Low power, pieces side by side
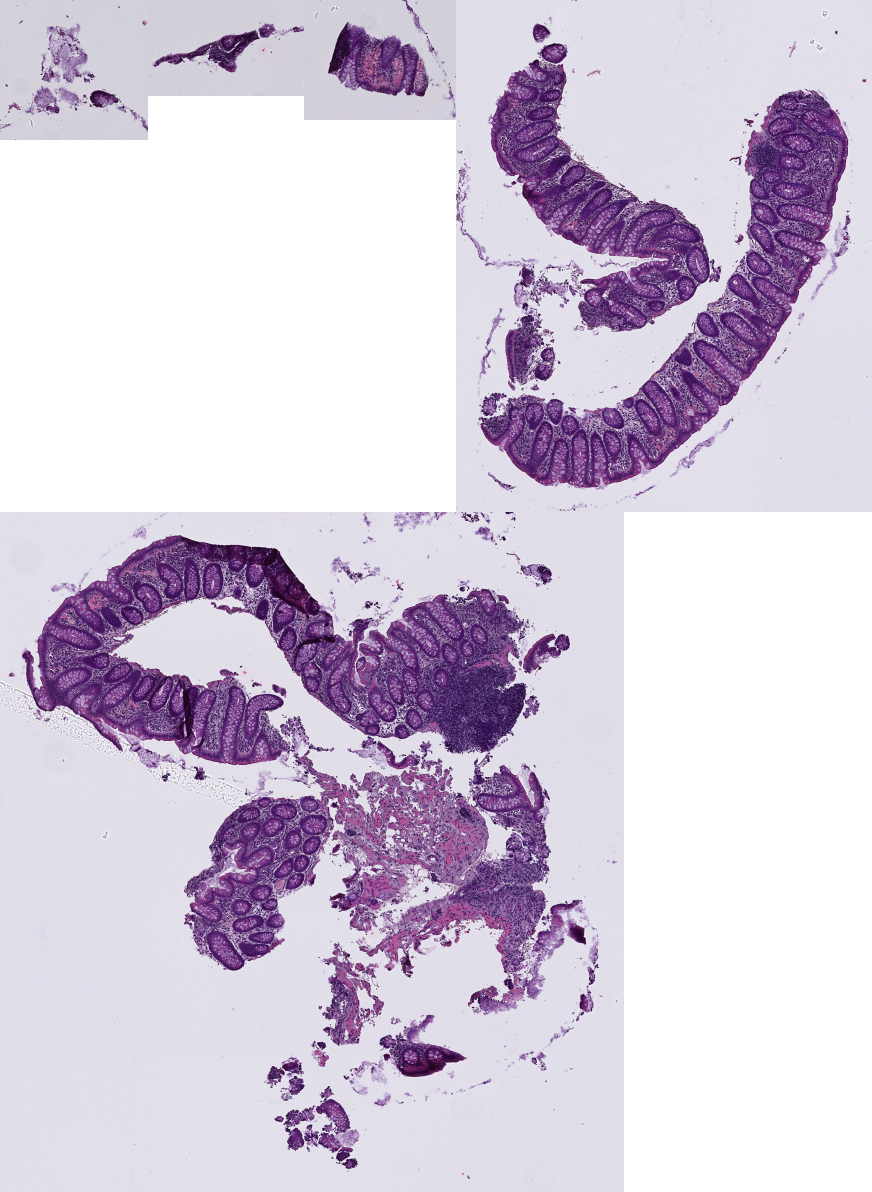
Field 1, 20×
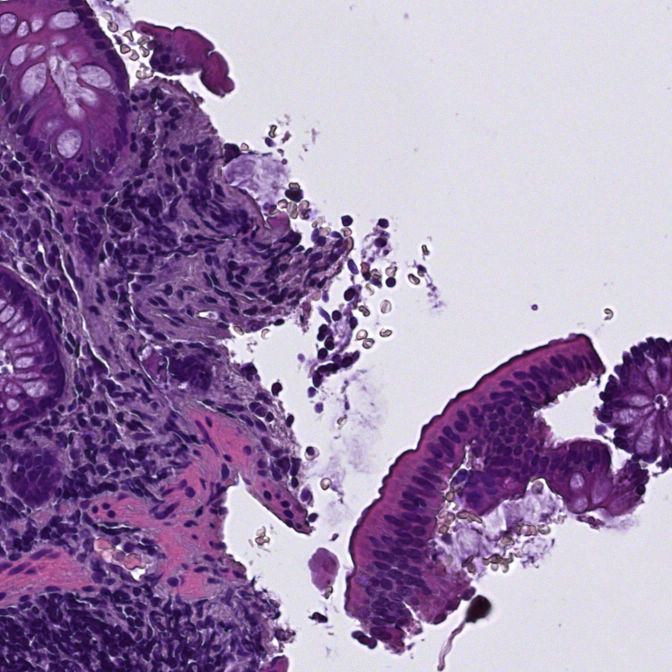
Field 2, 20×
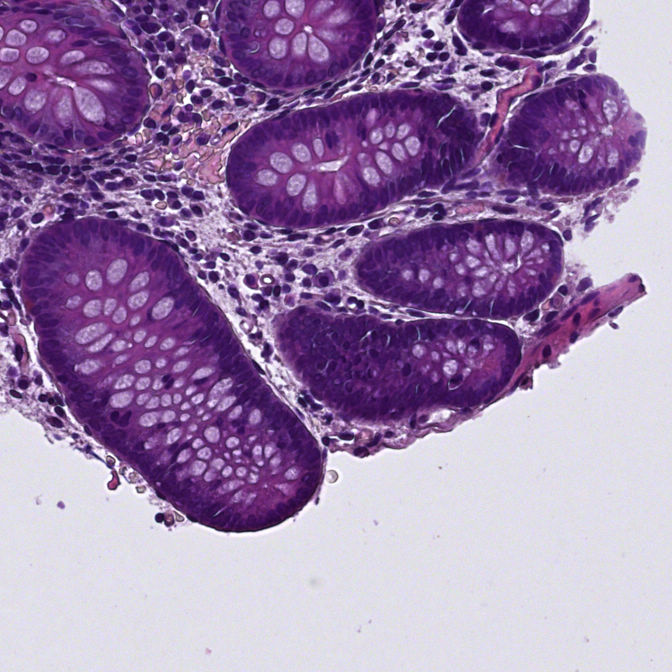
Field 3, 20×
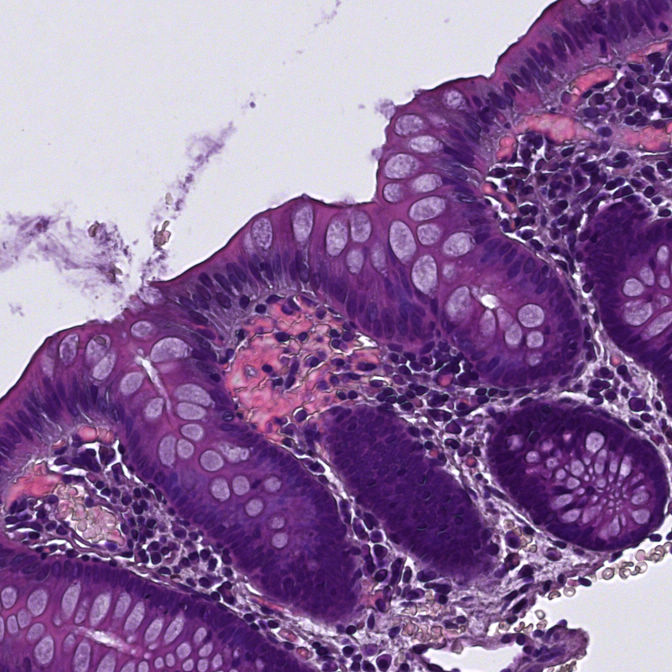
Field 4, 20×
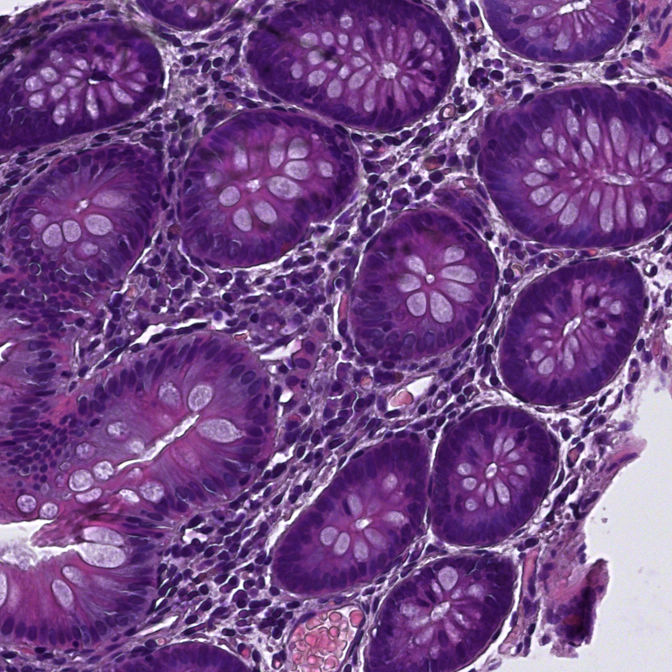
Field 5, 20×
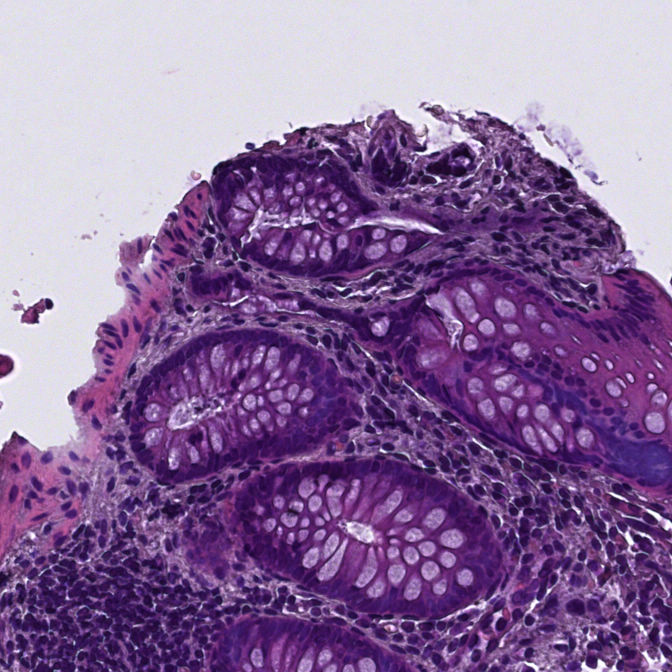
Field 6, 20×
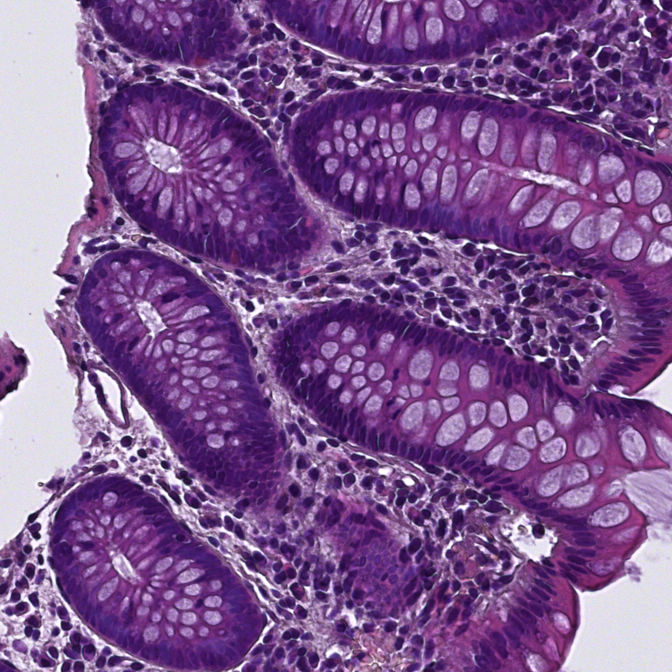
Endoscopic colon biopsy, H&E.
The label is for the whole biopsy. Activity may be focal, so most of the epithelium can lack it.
No active colitis: no neutrophils within the epithelium.